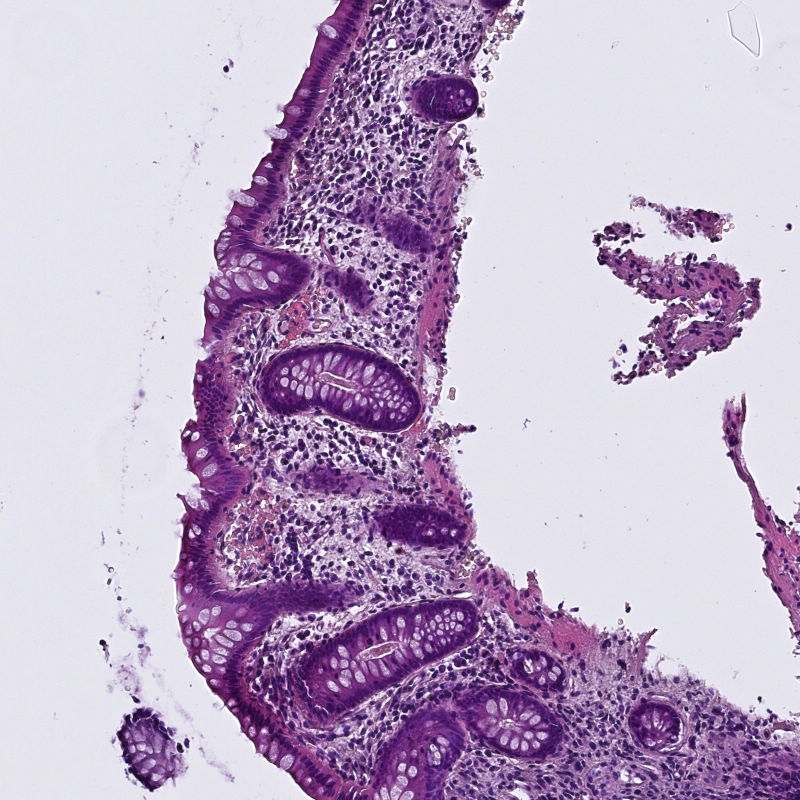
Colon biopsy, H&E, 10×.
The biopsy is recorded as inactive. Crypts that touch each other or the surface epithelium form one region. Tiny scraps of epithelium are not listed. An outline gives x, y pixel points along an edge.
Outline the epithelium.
340,0 317,29 309,64 283,109 270,151 259,163 250,186 233,202 214,246 218,273 204,292 201,346 206,356 196,365 193,381 196,418 181,436 187,466 198,479 199,497 185,504 181,521 183,533 175,570 178,620 191,661 238,721 242,733 258,753 287,773 311,798 445,799 445,781 466,744 464,725 478,740 509,758 539,762 553,756 562,742 564,730 559,719 524,693 500,686 477,688 460,699 454,711 427,708 410,716 380,749 371,785 361,792 289,737 273,712 250,693 246,682 246,659 279,617 337,609 355,593 347,585 292,578 253,588 232,588 217,554 222,527 235,515 232,508 247,479 227,450 227,429 237,403 226,366 227,347 248,312 288,301 304,288 311,274 308,263 293,253 262,247 259,235 284,201 294,152 322,109 334,75 374,0
415,91 415,109 436,122 462,121 471,117 479,106 475,86 460,76 442,76 424,82
352,205 350,220 377,230 397,250 412,255 423,255 431,250 430,235 407,216 388,210 374,199 358,199
261,375 259,394 279,416 323,410 361,428 394,433 423,411 419,393 397,365 340,343 295,347
325,274 337,293 354,309 367,312 372,306 373,293 365,280 350,269 335,268
300,476 306,488 323,494 333,493 357,497 361,491 361,478 354,472 343,472 326,467 314,472 305,472
377,523 387,539 425,549 456,547 470,531 464,515 427,504 399,505 383,514
473,604 446,598 388,609 324,641 286,673 311,724 327,725 458,651 479,628
138,709 126,719 118,738 131,773 153,791 174,776 178,758 163,722 150,711
517,654 511,670 519,681 549,695 565,690 569,674 560,659 543,649 526,649
646,700 630,713 628,726 637,742 646,751 654,754 678,740 682,720 672,706 659,700
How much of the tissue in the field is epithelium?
About 35%.